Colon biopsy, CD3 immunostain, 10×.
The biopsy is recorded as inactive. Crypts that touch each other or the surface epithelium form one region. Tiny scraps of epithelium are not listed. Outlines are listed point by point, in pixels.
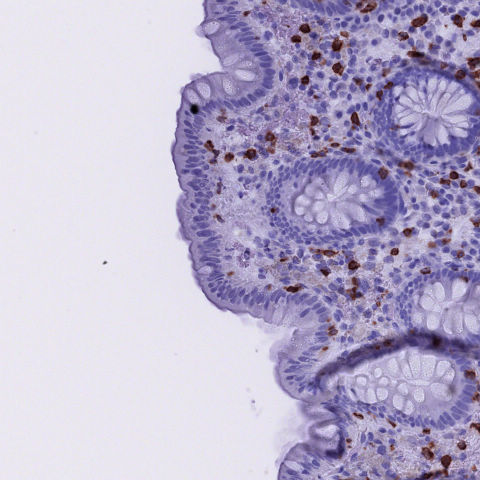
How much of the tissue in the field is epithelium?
About 50%.
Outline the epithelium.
203,0 199,34 219,68 195,76 180,91 170,147 180,190 175,217 192,277 207,301 281,331 272,353 274,379 296,403 303,430 281,459 276,479 321,479 346,457 359,415 423,433 461,425 479,402 479,270 451,265 419,273 393,299 394,316 404,328 400,334 329,361 337,330 326,303 297,286 262,283 238,264 224,224 226,178 217,130 274,91 278,65 251,18 250,0
287,1 301,10 308,11 322,17 337,18 338,17 344,17 346,15 352,13 365,0 287,0
434,61 404,67 381,86 373,108 378,135 423,165 465,152 479,139 478,89
401,192 388,171 359,157 284,163 257,189 249,221 298,244 325,245 389,230